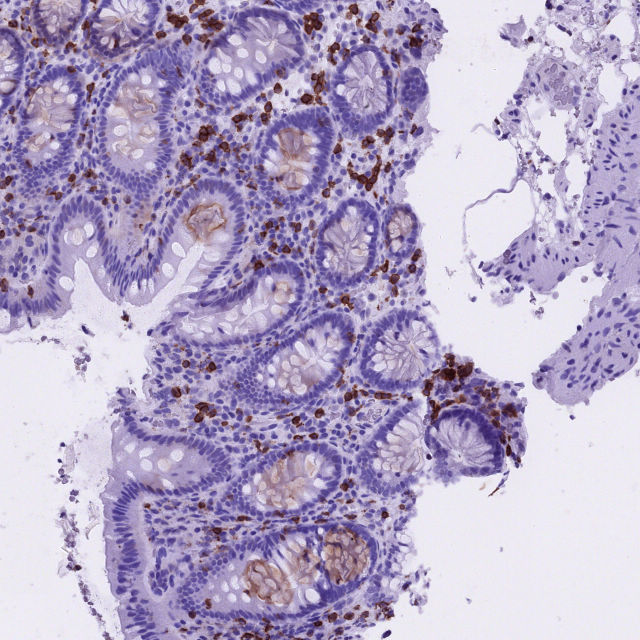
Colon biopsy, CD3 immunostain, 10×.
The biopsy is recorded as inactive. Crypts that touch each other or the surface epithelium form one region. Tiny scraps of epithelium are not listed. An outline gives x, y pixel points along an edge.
Epithelium:
(184, 43) (149, 50) (114, 80) (98, 113) (97, 157) (131, 199) (111, 226) (103, 209) (85, 197) (62, 206) (36, 282) (16, 288) (0, 280) (0, 334) (62, 318) (72, 307) (79, 260) (111, 301) (147, 305) (179, 274) (195, 245) (204, 248) (153, 329) (157, 343) (228, 350) (276, 335) (295, 315) (306, 281) (288, 261) (265, 265) (235, 290) (216, 293) (247, 233) (243, 198) (223, 180) (194, 184) (171, 209) (153, 247) (142, 249) (154, 196) (175, 164) (172, 114) (191, 58)
(5, 27) (0, 27) (0, 123) (19, 88) (26, 58) (18, 35)
(70, 66) (52, 67) (35, 81) (19, 112) (12, 156) (29, 193) (64, 170) (74, 156) (84, 84)
(32, 23) (50, 47) (60, 46) (81, 23) (89, 0) (34, 0) (31, 5)
(84, 36) (98, 55) (118, 56) (153, 30) (160, 4) (158, 0) (102, 0) (87, 20)
(288, 15) (263, 7) (242, 11) (211, 42) (201, 63) (198, 87) (218, 105) (238, 104) (288, 77) (305, 56) (301, 33)
(321, 112) (307, 109) (289, 113) (266, 133) (255, 172) (262, 192) (279, 208) (302, 205) (323, 181) (333, 129)
(420, 69) (412, 66) (401, 74) (396, 95) (393, 74) (382, 52) (372, 45) (358, 46) (343, 57) (328, 87) (329, 100) (349, 133) (371, 133) (397, 104) (409, 119) (424, 107) (428, 84)
(411, 206) (395, 203) (380, 217) (364, 200) (343, 201) (317, 233) (315, 262) (323, 279) (336, 289) (364, 282) (375, 265) (380, 239) (389, 258) (398, 262) (410, 258) (422, 228)
(354, 323) (335, 312) (313, 318) (233, 370) (224, 380) (226, 389) (253, 409) (301, 405) (318, 398) (344, 370) (356, 334)
(414, 310) (391, 310) (378, 319) (361, 353) (359, 371) (379, 389) (416, 389) (430, 373) (438, 372) (445, 365) (445, 347) (433, 323)
(109, 399) (110, 416) (117, 417) (110, 423) (111, 466) (100, 495) (102, 536) (123, 639) (181, 639) (172, 624) (184, 617) (221, 623) (297, 620) (363, 586) (372, 607) (398, 601) (406, 575) (403, 563) (416, 552) (405, 517) (393, 525) (381, 566) (377, 541) (359, 524) (287, 526) (218, 548) (156, 600) (146, 584) (149, 561) (142, 506) (152, 498) (193, 495) (225, 482) (233, 470) (232, 459) (208, 440) (154, 430) (128, 387) (119, 387)
(341, 458) (320, 442) (305, 441) (273, 451) (229, 484) (225, 502) (231, 509) (258, 519) (306, 512) (324, 502) (338, 487) (343, 473)
(418, 400) (395, 410) (358, 455) (361, 483) (377, 496) (392, 498) (402, 494) (423, 473) (424, 460) (417, 444) (422, 404)
(430, 419) (422, 434) (432, 455) (432, 472) (436, 478) (448, 484) (461, 477) (494, 475) (502, 469) (504, 460) (499, 436) (482, 415) (472, 409) (456, 407)
Epithelium makes up about 45% of the tissue, in 15 regions, 5 cut by the border.